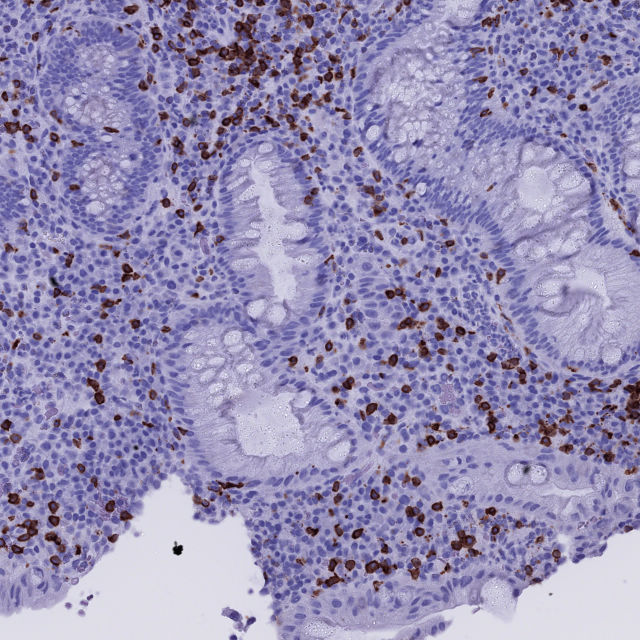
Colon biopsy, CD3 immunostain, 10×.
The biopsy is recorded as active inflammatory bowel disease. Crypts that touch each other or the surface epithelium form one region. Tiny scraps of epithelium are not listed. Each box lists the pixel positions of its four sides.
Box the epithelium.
left=39, top=19, right=164, bottom=236
left=353, top=0, right=639, bottom=375
left=0, top=167, right=29, bottom=269
left=164, top=138, right=365, bottom=491
left=355, top=256, right=403, bottom=341
left=375, top=444, right=639, bottom=546
left=0, top=564, right=68, bottom=618
left=278, top=568, right=522, bottom=639
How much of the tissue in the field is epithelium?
About 40%.